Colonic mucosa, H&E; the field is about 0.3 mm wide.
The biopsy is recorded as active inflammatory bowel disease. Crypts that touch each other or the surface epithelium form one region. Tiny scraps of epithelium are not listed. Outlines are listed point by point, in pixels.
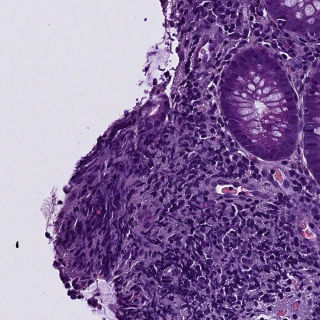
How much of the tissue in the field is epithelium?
About 15%.
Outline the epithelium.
(168, 96) (164, 94) (156, 95) (144, 105) (141, 113) (143, 125) (146, 129) (157, 126) (165, 120) (171, 103)
(243, 51) (219, 87) (228, 129) (247, 151) (270, 162) (288, 158) (302, 132) (305, 157) (319, 185) (319, 67) (309, 80) (301, 121) (282, 64) (261, 47)
(265, 0) (270, 14) (287, 30) (301, 36) (319, 37) (319, 0)